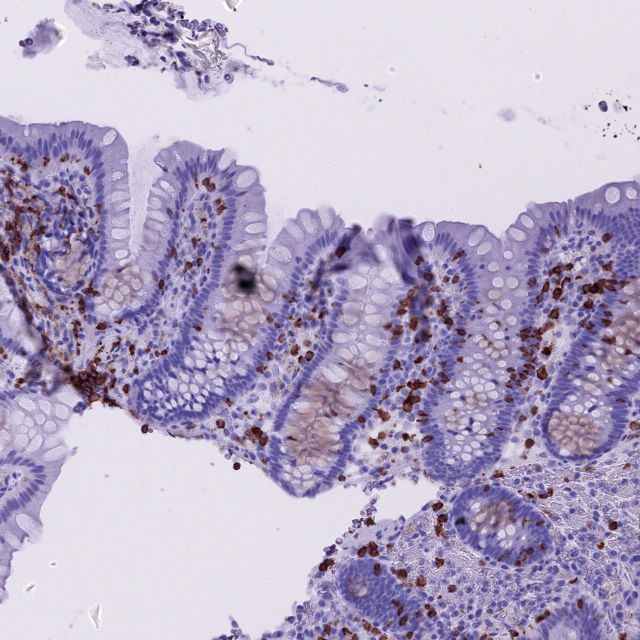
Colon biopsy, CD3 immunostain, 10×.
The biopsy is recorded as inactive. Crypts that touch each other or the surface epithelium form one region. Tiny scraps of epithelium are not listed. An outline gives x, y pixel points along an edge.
Epithelium makes up about 55% of the tissue, in 5 regions, 3 cut by the border.
Epithelium:
0,115 5,159 31,170 77,164 91,178 96,236 75,219 56,220 37,240 34,271 49,290 70,296 92,265 80,310 99,331 160,305 186,204 199,187 217,194 219,233 209,277 180,320 170,352 133,384 136,420 160,428 202,421 234,405 267,370 307,274 326,255 336,295 327,325 276,415 267,464 271,478 295,498 330,491 352,458 352,436 390,394 417,269 437,259 458,289 439,370 417,412 422,457 435,482 471,479 500,460 519,416 526,363 539,341 544,260 570,234 593,231 607,245 613,270 592,319 559,367 540,435 553,457 569,463 599,458 625,435 639,392 638,181 613,181 573,199 535,204 501,236 479,224 390,219 369,237 330,209 304,209 271,242 261,174 223,149 179,141 155,159 157,175 134,234 129,148 116,130 81,121 20,123
8,276 0,278 0,355 24,361 27,375 15,388 0,391 0,468 20,472 20,481 0,504 0,604 7,595 13,555 43,529 42,506 68,456 60,433 90,404 46,358 52,341
456,499 452,509 456,530 464,543 484,556 523,567 544,560 557,542 548,521 508,490 476,485
341,568 337,578 340,592 362,616 394,631 419,626 423,620 421,602 386,566 374,560 356,560
639,591 638,608 618,633 612,632 595,603 581,597 561,603 539,617 528,631 505,639 639,639